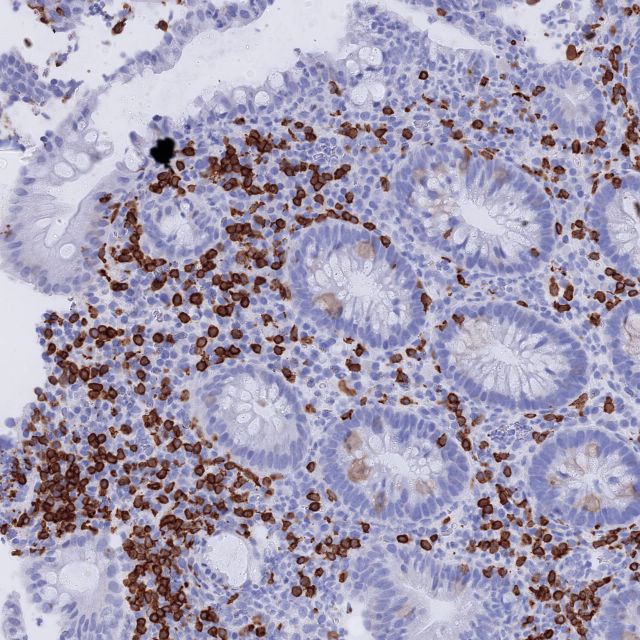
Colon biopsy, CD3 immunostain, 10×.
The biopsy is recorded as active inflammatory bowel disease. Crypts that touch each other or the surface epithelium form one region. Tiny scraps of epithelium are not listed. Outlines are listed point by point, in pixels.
Epithelium:
0,53 0,123 10,123 8,110 16,103 39,107 55,100 67,104 82,86 74,78 54,77 46,81 39,66 17,50
0,266 44,296 77,296 102,272 107,239 121,197 167,147 219,123 272,114 299,97 328,95 341,108 354,113 377,111 404,66 433,72 454,69 483,76 503,88 511,86 528,96 554,128 579,139 592,138 603,129 604,97 595,81 573,62 540,61 533,48 498,15 500,10 526,0 393,0 423,12 430,24 442,23 486,44 490,52 436,43 426,29 417,28 408,18 379,3 356,0 349,8 337,55 302,52 291,68 261,84 217,90 208,99 197,97 193,103 196,112 178,121 165,114 154,115 146,125 149,139 131,131 130,146 123,158 79,202 57,234 51,229 56,221 61,223 65,208 50,190 91,173 114,153 113,143 101,141 92,118 101,104 100,96 108,94 114,83 124,85 137,77 144,78 146,73 157,75 173,69 184,48 196,37 247,26 275,2 226,1 218,5 212,0 128,0 174,4 186,11 163,27 161,40 154,48 128,57 104,78 102,86 86,90 73,110 24,158 28,162 18,171 0,219
23,0 30,10 53,25 63,21 66,31 73,27 75,19 85,14 88,6 99,0 112,0
639,35 629,59 630,89 639,113
0,138 0,150 18,151 23,154 29,148 28,143 16,130 14,130 9,135
144,208 143,232 154,249 169,259 198,257 218,240 219,231 210,211 187,195 160,199
309,229 288,265 290,297 302,316 324,331 375,350 403,347 420,332 427,320 429,298 411,265 389,241 365,228 339,222
394,175 398,214 436,253 495,275 528,274 550,261 551,203 512,165 438,143 413,151; excluding 460,200 463,198 479,204 490,213 495,221 501,224 504,231 501,234 490,234 471,225 460,211
630,174 605,183 587,215 592,239 605,259 639,281 639,176
215,374 199,391 208,433 225,451 259,471 297,466 307,450 310,427 295,390 277,373 253,364
435,331 431,356 442,376 479,404 512,412 556,409 588,384 590,363 579,341 511,303 459,306
625,301 612,312 606,322 604,334 614,368 639,395 639,297
350,411 328,433 319,457 329,492 350,509 381,522 419,522 464,492 468,460 435,423 383,406
533,458 528,483 537,505 565,525 602,530 629,525 639,516 639,458 612,435 595,429 563,433
11,594 4,602 2,608 2,635 5,639 29,639 19,598 17,595
24,571 30,603 42,614 59,616 57,639 131,638 120,561 109,535 72,535 46,549; excluding 61,572 66,566 72,565 73,568 71,570 73,572 82,571 85,578 90,579 92,584 89,587 83,587 81,590 68,588 66,586 66,583 69,581 68,578
345,574 372,639 492,639 521,600 501,568 443,561 406,544 371,545
639,588 619,593 607,602 597,621 598,630 603,632 607,639 639,639
Epithelium makes up about 40% of the tissue, in 18 regions, 12 cut by the border.